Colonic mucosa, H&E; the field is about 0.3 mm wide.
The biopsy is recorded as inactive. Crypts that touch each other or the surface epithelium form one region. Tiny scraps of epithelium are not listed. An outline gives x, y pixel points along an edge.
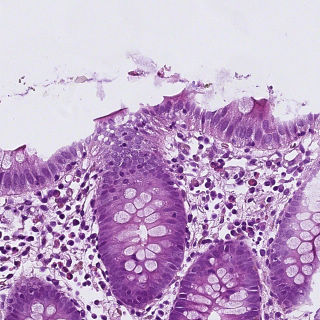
Epithelium:
0,153 0,196 46,187 84,162 101,168 97,249 115,296 140,308 170,285 188,240 184,196 166,161 166,142 173,132 202,133 256,150 310,138 318,146 317,155 279,220 270,252 270,286 280,310 289,312 310,293 319,268 319,211 309,209 304,191 319,172 319,112 281,121 267,100 255,98 211,110 185,90 138,112 107,114 92,137 46,160 22,147
251,250 239,241 222,241 205,252 183,278 169,319 208,319 212,312 219,319 261,319 263,288
7,300 5,319 85,319 70,298 38,278 19,280
Epithelium makes up about 55% of the tissue, in 3 regions, 3 cut by the border.